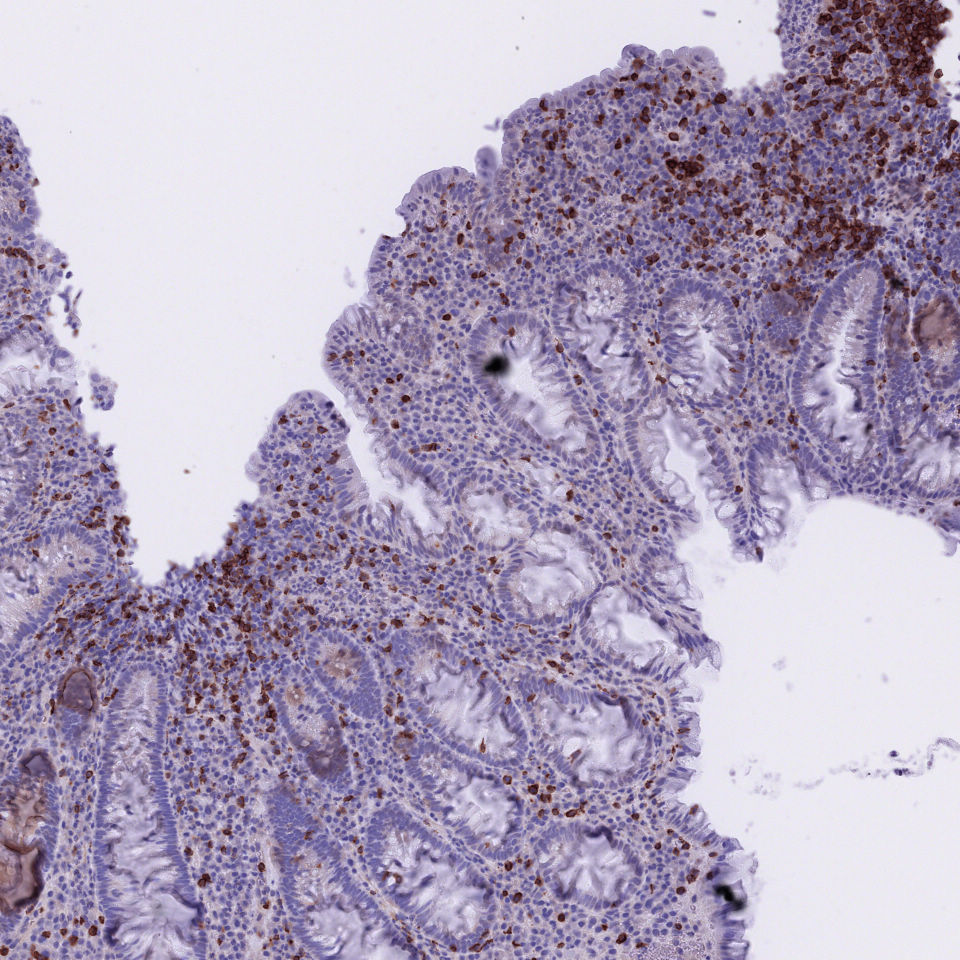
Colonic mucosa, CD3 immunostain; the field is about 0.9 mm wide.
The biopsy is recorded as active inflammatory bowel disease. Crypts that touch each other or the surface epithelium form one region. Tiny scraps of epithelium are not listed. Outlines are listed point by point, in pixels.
Epithelium:
724,70 705,47 666,50 658,57 644,46 628,45 622,51 618,68 606,69 598,77 591,76 553,95 531,99 503,122 501,153 490,146 481,148 476,154 475,172 454,166 419,177 396,213 409,230 428,202 457,207 467,215 480,254 489,264 501,268 510,263 520,249 520,225 513,206 512,180 522,135 536,118 552,110 573,110 594,94 611,90 628,72 634,59 657,69 688,66 720,82 725,78
0,167 0,232 27,235 41,216 35,194 28,183
383,234 373,248 365,273 364,299 348,306 326,333 322,366 342,394 345,406 365,423 365,433 372,436 369,448 380,472 394,480 399,490 420,489 429,522 422,527 401,500 385,496 374,501 347,443 350,427 329,398 316,389 296,392 274,412 258,448 245,463 245,473 256,483 266,481 282,421 295,406 309,401 321,409 329,423 331,437 321,458 343,523 426,559 446,559 467,544 488,555 504,555 506,563 496,591 509,618 526,627 547,630 573,625 593,655 652,682 668,700 676,751 669,767 655,781 651,802 667,825 709,853 697,893 713,929 712,959 748,959 750,942 744,934 749,925 744,915 750,903 743,881 734,880 739,871 734,854 741,847 734,838 710,828 702,807 688,806 678,799 695,775 680,759 700,753 695,743 700,730 698,716 679,708 678,694 686,687 681,677 685,664 668,652 662,641 638,643 628,639 620,615 647,619 664,637 684,648 695,666 704,660 713,665 720,646 702,631 665,616 655,603 618,579 605,550 575,524 555,515 545,516 487,470 468,470 454,481 441,468 415,459 400,446 385,417 340,361 345,344 362,338 384,342 418,365 431,360 432,334 418,310 390,281 391,258 400,238
953,234 943,249 943,253 953,266 954,269 959,273 959,231
45,325 21,322 0,334 0,407 26,395 54,394 68,400 74,396 74,357
93,368 88,374 90,386 89,398 96,408 109,410 114,406 115,392 118,385 109,377 102,376
483,318 467,340 466,355 499,420 568,466 597,464 600,436 546,326 525,312; excluding 525,358 528,359 528,364 531,368 530,376 538,385 542,395 541,399 526,395 513,388 509,382 514,373 515,364
597,261 556,285 550,321 598,397 621,419 638,479 669,512 661,533 637,551 639,578 658,603 702,627 678,544 698,528 702,515 687,481 666,466 671,450 666,427 696,461 697,479 728,532 733,554 747,561 762,561 766,549 785,536 791,493 810,503 847,495 813,451 775,434 749,445 747,486 741,483 711,417 737,398 746,382 746,343 730,297 694,278 668,286 658,309 664,356 654,376 630,330 638,285 619,263
870,259 846,269 810,319 782,292 768,295 757,312 762,336 776,351 794,349 806,331 791,376 792,403 812,436 860,484 878,480 888,463 875,388 887,284; excluding 841,335 843,336 843,347 839,351 840,361 835,370 835,379 838,383 845,386 852,394 851,400 842,411 840,411 837,407 838,396 827,375 827,369 835,362 834,352 836,350 836,342
897,340 888,357 886,407 893,437 893,478 911,497 945,505 933,525 945,543 956,549 959,545 959,429 941,423 931,410 918,382 910,348 904,340
929,288 914,300 912,336 928,387 945,391 959,381 959,311 949,294
38,405 14,407 0,416 0,534 40,487 50,435 48,413
99,536 64,522 0,548 0,667 73,588 102,573 109,550
331,629 314,634 307,645 310,674 297,666 281,670 273,701 289,741 313,774 341,792 349,785 349,751 327,697 373,720 383,712 383,693 365,652 350,635
384,636 408,706 438,738 400,745 406,772 441,822 488,859 503,861 521,849 524,804 460,755 515,768 532,733 540,755 574,787 599,791 633,784 652,762 654,736 625,697 532,670 518,676 513,699 439,632 399,628
45,749 29,751 1,780 0,940 38,902 58,842 60,779
84,665 62,674 54,706 56,725 71,749 78,749 87,739 97,711 96,680
140,662 120,674 104,724 92,844 104,938 116,959 208,959 165,770 174,695 167,672
271,788 265,797 270,857 299,943 315,959 421,959 294,789
377,810 366,827 363,850 370,876 384,896 424,934 450,950 476,948 498,921 492,886 400,806
541,834 530,859 559,900 604,911 620,907 636,893 643,877 641,860 605,826 560,821
Epithelium makes up about 45% of the tissue, in 21 regions, 11 cut by the border.